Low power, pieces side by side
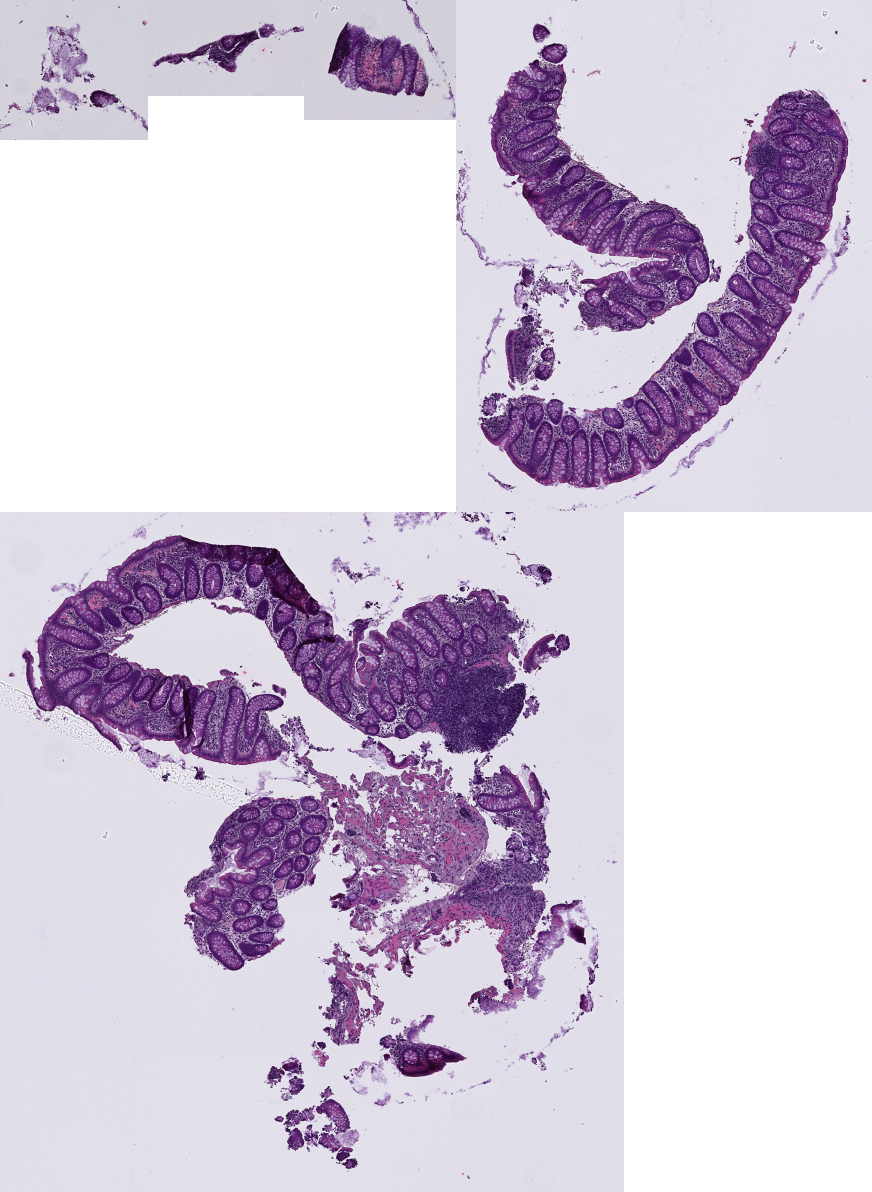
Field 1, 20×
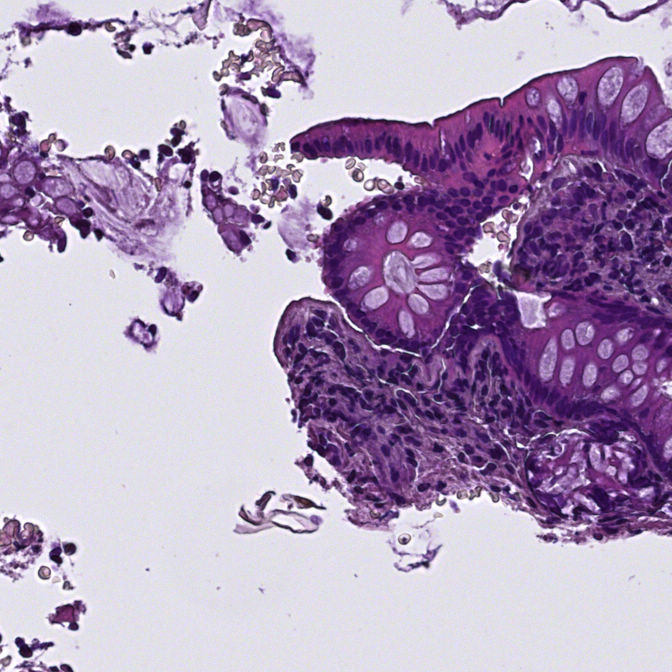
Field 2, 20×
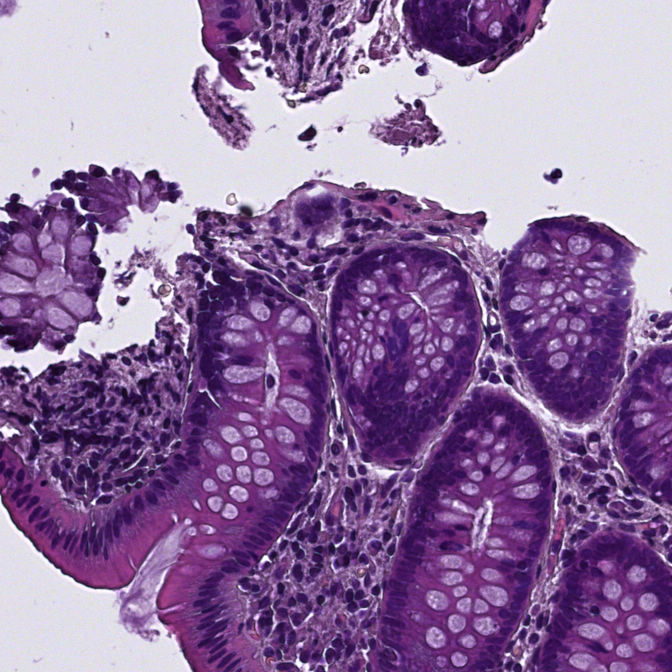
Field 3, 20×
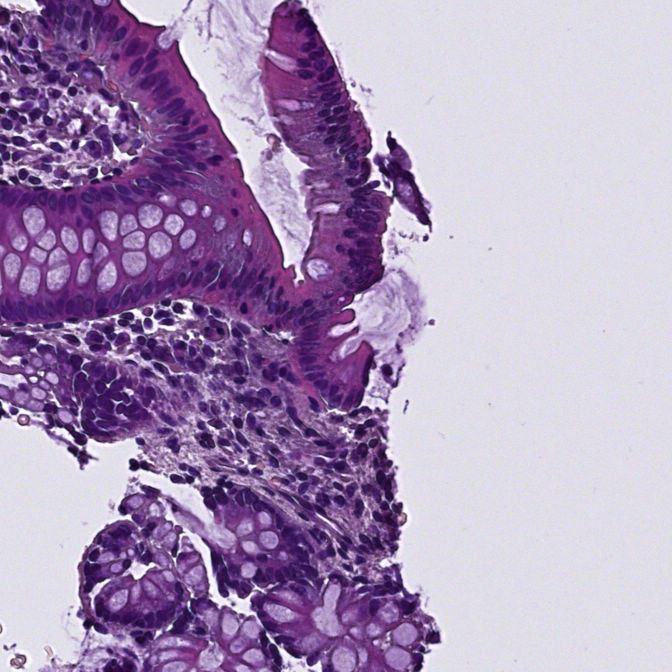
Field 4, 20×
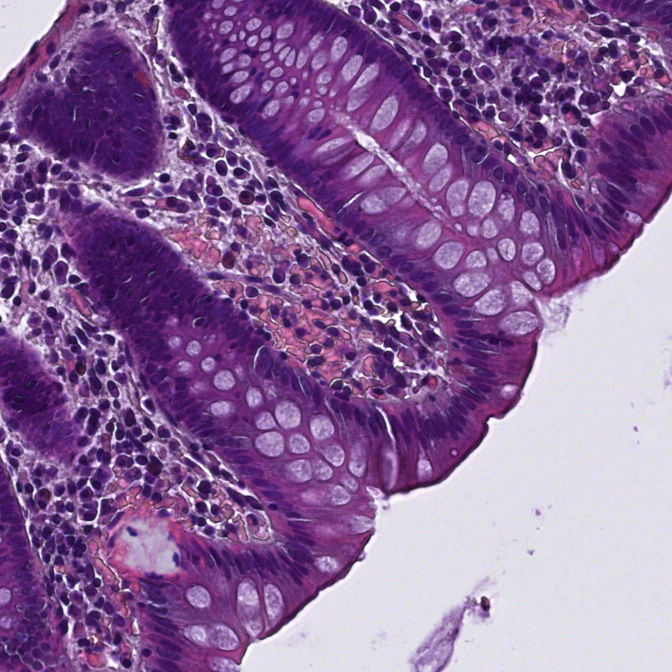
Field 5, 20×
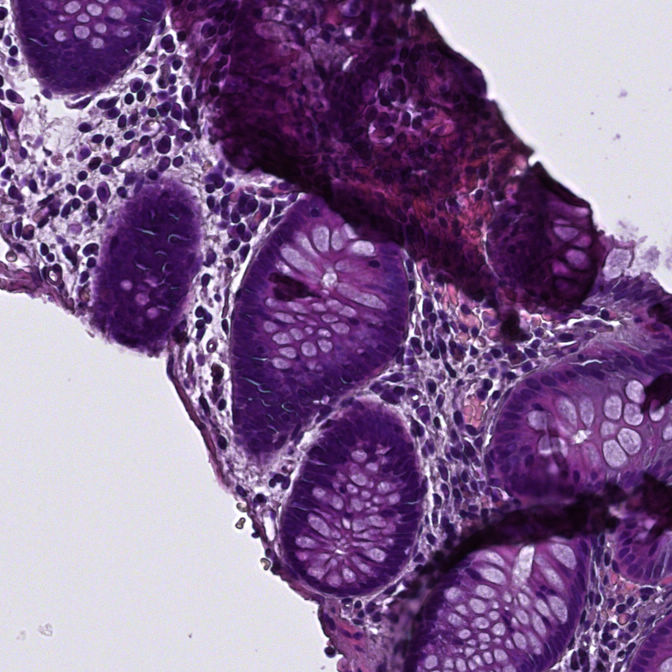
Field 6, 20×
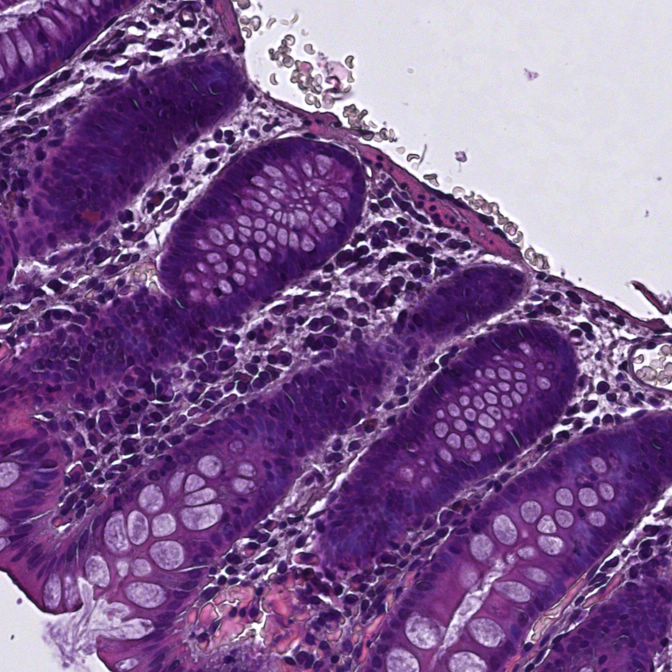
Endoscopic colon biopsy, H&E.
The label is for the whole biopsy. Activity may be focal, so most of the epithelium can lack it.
No active colitis: no neutrophils within the epithelium.